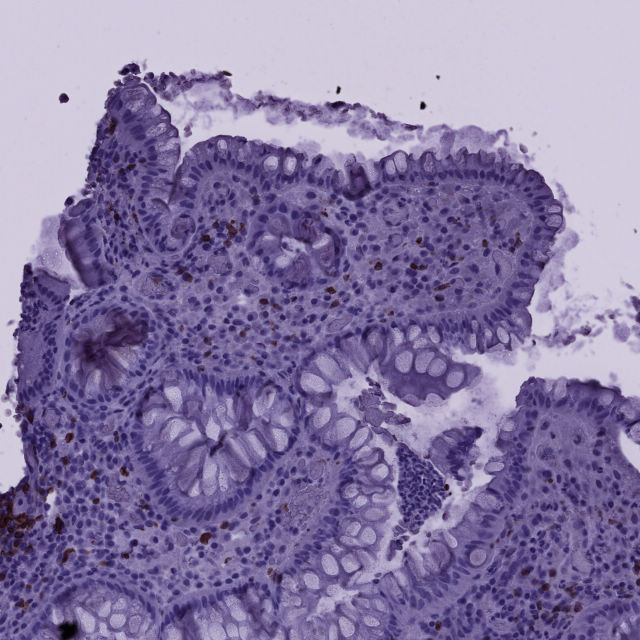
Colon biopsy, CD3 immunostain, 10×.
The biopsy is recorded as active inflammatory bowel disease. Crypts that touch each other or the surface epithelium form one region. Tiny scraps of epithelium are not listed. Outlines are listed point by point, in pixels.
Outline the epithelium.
113,92 108,116 142,156 136,210 160,255 189,243 202,194 226,174 264,191 310,186 347,199 417,183 488,185 520,202 529,226 496,303 354,326 316,344 292,380 299,409 263,373 176,361 163,367 137,402 128,438 142,485 173,522 204,526 238,513 303,436 327,458 319,505 271,582 197,591 162,611 135,589 88,578 54,597 17,639 406,639 493,558 506,519 531,486 537,428 552,413 600,433 639,498 639,470 620,443 625,435 639,446 639,399 595,380 532,377 497,423 492,443 501,454 484,468 491,479 452,525 390,567 379,555 396,499 392,438 344,405 339,391 374,371 394,396 421,408 480,382 481,369 458,353 513,357 531,335 537,287 562,253 561,200 541,172 502,149 418,144 341,162 221,134 185,151 172,114 146,86 128,79
88,197 61,217 57,237 81,282 89,288 97,288 106,279 106,269 96,224 97,204 94,198
264,208 251,226 250,264 259,275 298,291 317,291 340,277 344,245 320,214 289,199
36,267 32,288 49,321 33,331 17,332 13,363 18,371 18,402 35,403 52,387 58,367 69,389 88,404 117,400 146,373 161,350 162,331 156,318 142,304 127,300 100,301 69,313 65,309 69,281
452,427 431,441 427,454 433,465 444,475 458,482 469,483 471,482 469,466 475,463 476,455 480,453 475,442 484,430 479,426 470,425
639,599 614,600 587,609 576,620 568,639 639,639
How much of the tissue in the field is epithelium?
About 45%.